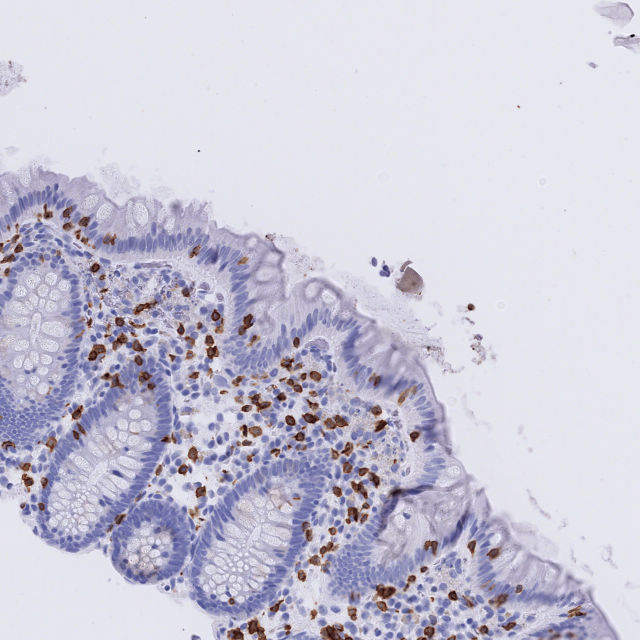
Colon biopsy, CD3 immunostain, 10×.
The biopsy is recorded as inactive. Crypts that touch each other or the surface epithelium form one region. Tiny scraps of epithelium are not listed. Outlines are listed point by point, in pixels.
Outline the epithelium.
(52, 244) (8, 269) (0, 293) (0, 440) (7, 444) (51, 433) (80, 381) (87, 326) (81, 283)
(0, 174) (0, 243) (25, 221) (43, 219) (118, 261) (185, 260) (226, 292) (229, 320) (220, 348) (237, 372) (259, 376) (322, 337) (335, 345) (347, 388) (404, 412) (416, 474) (331, 557) (324, 588) (331, 602) (362, 603) (371, 592) (414, 577) (465, 538) (475, 584) (491, 603) (558, 612) (515, 639) (621, 639) (593, 590) (559, 563) (526, 550) (505, 518) (493, 513) (486, 490) (473, 486) (419, 352) (361, 313) (330, 280) (316, 276) (291, 286) (286, 253) (274, 237) (219, 227) (205, 203) (178, 199) (165, 206) (139, 194) (119, 204) (86, 176) (70, 178) (43, 167) (27, 175)
(137, 357) (57, 443) (42, 483) (37, 522) (43, 539) (66, 553) (110, 534) (116, 569) (147, 584) (177, 574) (192, 533) (185, 513) (158, 500) (137, 505) (173, 424) (172, 387) (162, 365)
(326, 451) (263, 466) (210, 508) (188, 574) (202, 610) (245, 619) (276, 598) (332, 477)
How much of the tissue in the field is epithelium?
About 55%.